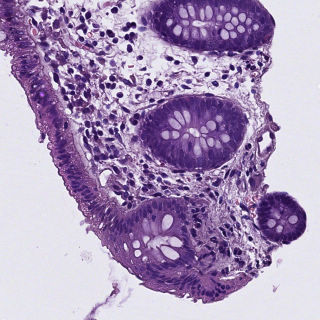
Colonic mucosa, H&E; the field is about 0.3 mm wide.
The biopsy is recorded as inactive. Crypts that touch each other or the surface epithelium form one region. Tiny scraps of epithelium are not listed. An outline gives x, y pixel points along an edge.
Epithelium:
0,0 0,46 11,57 12,71 24,92 32,96 35,119 49,140 51,156 91,230 115,259 146,287 164,294 213,303 246,286 252,279 243,272 228,278 217,270 195,270 195,264 206,257 207,251 191,238 192,211 188,203 180,198 159,197 127,210 90,173 20,0
146,117 140,127 144,146 163,163 188,172 209,171 228,161 248,126 236,102 195,94 171,99
141,17 160,39 193,53 257,49 269,42 276,25 255,0 161,0
274,192 261,200 258,207 258,227 265,238 286,245 305,232 307,216 292,197 283,192
Epithelium makes up about 45% of the tissue, in 4 regions, 2 cut by the border.